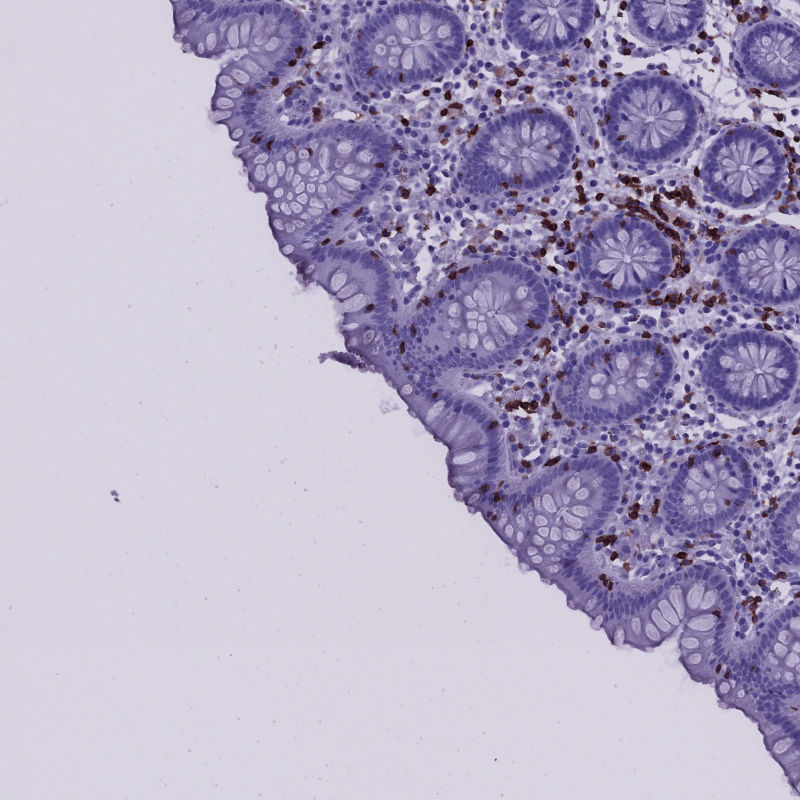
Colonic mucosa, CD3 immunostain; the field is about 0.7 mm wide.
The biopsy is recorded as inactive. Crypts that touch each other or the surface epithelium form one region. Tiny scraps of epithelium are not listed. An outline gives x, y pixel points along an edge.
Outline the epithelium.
169,0 184,48 198,58 229,57 215,78 210,118 226,129 249,184 265,196 281,254 304,285 333,300 348,364 385,380 446,448 456,498 611,643 647,651 675,638 690,678 757,726 799,797 799,599 740,642 722,567 701,561 661,581 619,580 622,568 603,566 594,540 619,502 618,469 592,455 512,478 499,423 459,385 462,374 512,360 542,330 550,301 541,278 493,258 453,270 403,308 381,256 337,241 386,178 388,134 348,120 296,130 273,112 309,43 303,14 272,1
463,23 447,7 428,1 390,5 356,30 348,70 365,88 434,81 446,75 461,56
567,121 541,107 514,110 491,121 462,155 459,178 464,191 483,198 504,191 535,191 565,172 575,137
504,27 512,40 528,51 546,54 564,50 591,27 595,0 507,0
670,78 632,77 612,91 603,125 615,153 637,163 662,162 688,145 697,127 696,103
629,4 630,20 637,32 657,43 686,39 705,13 704,0 630,0
753,126 728,131 710,146 703,159 702,175 708,190 733,207 763,202 778,190 784,176 782,154 769,136
761,24 741,41 741,66 749,76 770,88 787,89 799,83 799,32 781,22
608,217 581,240 578,256 586,281 596,293 611,299 631,299 649,292 671,269 668,244 646,222
744,232 733,242 721,265 729,286 758,304 784,305 799,300 799,232 783,226 762,226
672,353 651,339 599,347 562,366 555,400 565,415 579,423 622,423 650,407 665,390 674,372
733,333 706,358 704,383 732,406 748,411 774,407 787,397 795,383 795,354 777,335 751,330
736,448 717,445 681,465 662,498 667,529 678,535 706,536 745,508 753,493 753,472
799,491 794,493 774,515 768,531 778,556 784,563 799,569
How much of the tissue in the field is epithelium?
About 55%.